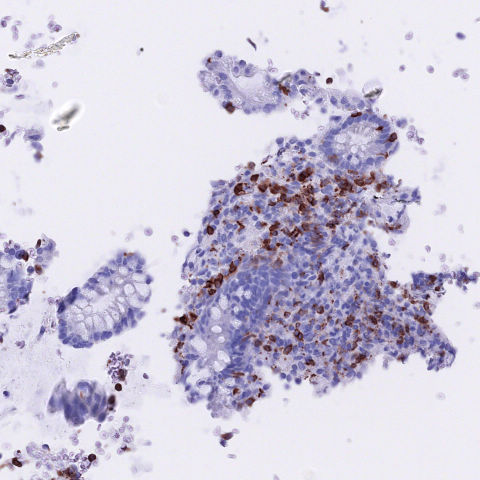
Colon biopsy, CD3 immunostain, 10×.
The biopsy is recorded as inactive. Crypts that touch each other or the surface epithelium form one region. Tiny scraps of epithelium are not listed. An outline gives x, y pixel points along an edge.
Epithelium:
202,60 204,68 197,74 201,87 227,113 240,110 246,115 268,115 285,109 297,98 309,112 309,100 321,114 328,112 329,105 340,109 341,114 332,111 328,116 331,127 320,141 320,149 331,165 356,175 360,185 373,183 395,152 397,135 386,114 374,106 383,91 380,86 368,92 364,87 360,94 323,88 317,83 319,72 304,68 278,78 271,75 276,71 272,68 260,69 219,49
44,234 33,247 25,248 10,239 0,250 1,313 12,315 25,304 32,291 33,275 46,280 45,270 58,252 55,242
140,255 119,253 59,303 57,335 63,344 91,347 121,334 144,315 152,276
49,399 50,412 61,413 74,425 83,425 88,419 103,420 115,408 114,399 96,384 86,381 72,388 60,384
268,257 254,257 235,279 206,292 201,317 174,354 188,394 203,398 220,416 249,395 251,334 275,293 290,282 284,265
Epithelium makes up about 30% of the tissue, in 5 regions, 1 cut by the border.